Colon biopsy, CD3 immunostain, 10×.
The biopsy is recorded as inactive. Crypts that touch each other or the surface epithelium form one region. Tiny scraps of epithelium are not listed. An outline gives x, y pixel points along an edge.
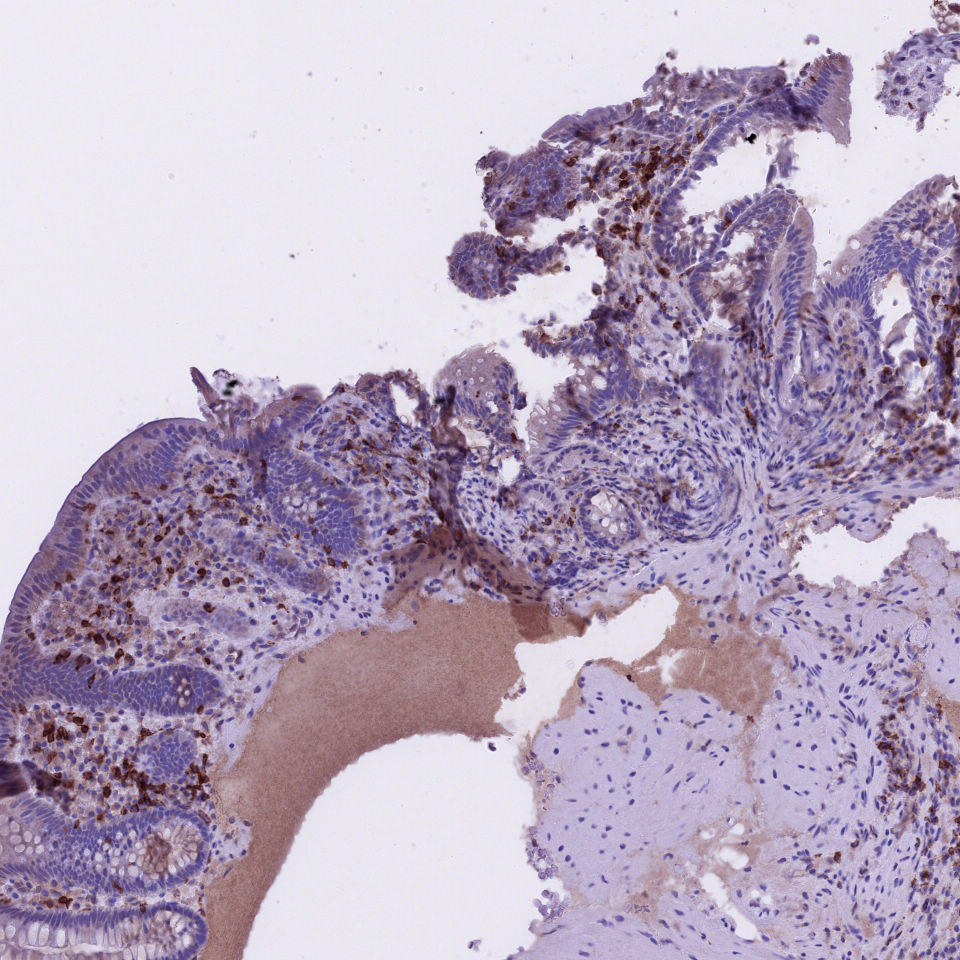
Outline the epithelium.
959,281 959,207 950,197 939,201 949,186 959,188 953,174 937,173 916,184 852,235 820,273 813,218 799,197 786,189 731,201 716,212 687,215 683,193 694,190 699,173 717,166 718,157 739,140 752,144 773,131 825,132 837,141 850,137 854,68 841,52 818,59 803,80 777,64 698,66 680,72 660,61 642,84 642,97 565,115 546,131 543,143 518,155 496,149 476,164 485,174 486,186 507,194 495,214 498,231 509,239 525,236 540,219 565,218 578,206 580,173 571,145 594,144 618,128 657,137 680,135 697,113 720,100 754,96 715,130 660,201 650,240 660,262 674,270 690,269 687,291 706,321 715,315 731,330 746,331 771,293 773,402 783,419 807,420 812,403 834,374 833,321 840,312 848,311 862,323 873,352 891,367 896,359 890,349 903,342 914,319 914,348 898,359 903,368 924,365 933,335 919,293 919,273 950,250; excluding 897,277 901,285 906,288 911,311 898,320 883,338 881,335 883,320 877,315 874,304 883,300 881,291 888,287 894,277
447,270 462,293 476,300 503,293 519,276 544,273 562,251 555,245 533,250 506,246 474,231 453,246
789,140 782,141 778,145 772,164 773,169 783,180 787,180 792,176 797,159 792,142
515,372 504,358 474,348 452,358 433,379 431,391 416,385 406,393 416,403 412,419 397,411 392,397 385,403 385,413 412,435 423,434 434,423 437,445 461,456 467,455 468,432 483,433 514,446 518,437 510,391
533,337 529,341 533,352 543,358 565,357 574,372 555,387 552,397 527,423 529,467 551,476 579,464 616,465 618,460 610,451 571,438 610,408 640,398 643,378 621,342 603,337 580,341
699,345 690,353 687,377 696,398 714,412 723,400 725,358 717,347
314,387 302,384 258,413 242,399 209,399 200,418 164,418 135,430 72,489 17,586 0,645 0,959 193,959 209,935 205,918 175,902 31,910 3,896 1,887 15,877 55,880 93,896 166,892 204,868 211,841 207,820 197,810 158,806 108,823 79,823 33,795 15,757 20,722 36,702 182,717 224,695 220,679 196,665 111,675 82,655 43,652 33,620 49,596 83,569 101,504 166,491 196,448 244,459 274,520 299,538 300,550 343,558 365,550 368,511 362,497 292,446 320,404
512,487 511,497 515,506 534,505 553,511 563,505 560,494 545,482 516,483
585,492 577,518 582,532 593,545 618,551 642,539 643,525 627,499 604,486
159,610 159,616 166,623 197,626 210,633 223,634 230,638 238,639 248,634 251,629 250,619 236,604 175,600 165,603
225,538 225,549 259,568 266,576 289,589 301,593 321,593 328,586 323,572 304,565 284,549 243,533 229,533
181,731 167,731 147,746 146,761 153,774 161,779 174,779 192,769 195,764 203,762 195,739
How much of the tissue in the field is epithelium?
About 25%.